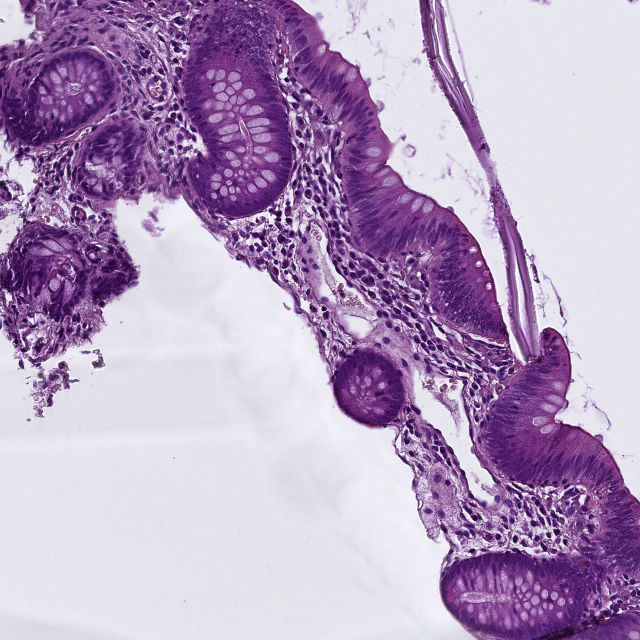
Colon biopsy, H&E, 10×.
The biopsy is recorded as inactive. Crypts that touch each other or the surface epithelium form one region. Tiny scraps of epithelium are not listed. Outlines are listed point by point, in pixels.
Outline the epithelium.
(108, 61) (88, 49) (48, 60) (29, 88) (3, 99) (4, 128) (16, 140) (39, 148) (88, 124) (118, 97) (119, 86)
(129, 120) (106, 123) (78, 154) (72, 177) (86, 196) (114, 198) (135, 181) (144, 163) (148, 139)
(217, 0) (182, 81) (186, 114) (206, 147) (188, 168) (203, 204) (234, 219) (272, 205) (291, 178) (293, 136) (270, 58) (278, 30) (298, 77) (344, 135) (343, 189) (356, 247) (382, 258) (427, 256) (434, 312) (452, 327) (505, 346) (509, 331) (479, 243) (450, 209) (409, 187) (388, 163) (393, 148) (358, 67) (331, 48) (315, 18) (292, 0)
(0, 265) (0, 279) (6, 288) (56, 319) (108, 302) (127, 287) (134, 273) (116, 250) (77, 231) (41, 222) (20, 228)
(358, 350) (338, 367) (333, 377) (336, 402) (347, 416) (362, 425) (385, 429) (399, 422) (407, 400) (406, 378) (391, 355) (372, 349)
(547, 328) (538, 355) (492, 405) (483, 445) (496, 469) (517, 482) (585, 487) (598, 499) (599, 534) (583, 555) (497, 551) (456, 562) (441, 576) (441, 599) (467, 629) (498, 639) (639, 639) (639, 608) (580, 628) (601, 577) (639, 581) (639, 500) (603, 444) (556, 417) (569, 404) (572, 360) (562, 336)
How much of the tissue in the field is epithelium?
About 45%.